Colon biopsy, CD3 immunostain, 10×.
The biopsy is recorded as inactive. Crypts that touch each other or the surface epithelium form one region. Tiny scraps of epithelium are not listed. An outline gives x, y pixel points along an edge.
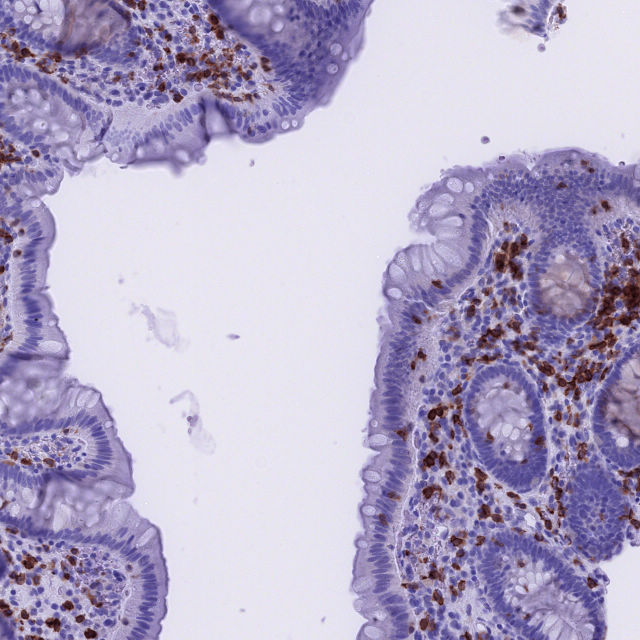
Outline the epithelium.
(374, 0) (203, 0) (207, 12) (261, 57) (268, 92) (248, 105) (203, 94) (141, 119) (134, 111) (102, 110) (24, 65) (0, 66) (0, 127) (43, 159) (36, 169) (0, 174) (0, 218) (19, 233) (15, 336) (0, 364) (0, 435) (62, 432) (87, 444) (84, 461) (72, 470) (35, 475) (0, 460) (0, 523) (32, 540) (100, 547) (122, 561) (129, 598) (113, 639) (160, 639) (170, 577) (160, 530) (130, 501) (131, 457) (95, 388) (67, 373) (69, 342) (47, 282) (56, 222) (43, 197) (58, 192) (64, 175) (102, 157) (173, 170) (204, 157) (217, 140) (255, 145) (299, 130) (363, 48)
(0, 0) (0, 29) (40, 51) (118, 67) (140, 59) (138, 28) (115, 0)
(502, 0) (510, 2) (508, 8) (499, 15) (508, 32) (523, 31) (538, 37) (545, 32) (548, 14) (555, 0)
(639, 165) (616, 166) (590, 152) (560, 149) (535, 161) (518, 157) (449, 170) (417, 201) (413, 223) (430, 240) (400, 250) (383, 275) (387, 318) (380, 324) (365, 444) (371, 453) (360, 474) (361, 530) (353, 541) (350, 587) (364, 619) (355, 639) (411, 639) (414, 630) (393, 536) (413, 476) (412, 393) (417, 376) (430, 366) (430, 331) (441, 310) (474, 277) (492, 228) (524, 219) (539, 233) (524, 297) (531, 336) (540, 348) (560, 347) (599, 304) (600, 216) (623, 209) (639, 216)
(490, 366) (469, 386) (464, 402) (467, 427) (489, 473) (514, 490) (525, 490) (541, 480) (548, 465) (543, 404) (521, 370)
(639, 341) (616, 361) (591, 414) (601, 452) (622, 468) (639, 465)
(595, 467) (579, 472) (569, 484) (566, 521) (581, 554) (606, 561) (622, 547) (633, 511) (615, 479)
(489, 541) (478, 569) (509, 626) (526, 639) (605, 639) (598, 598) (555, 549) (520, 529)
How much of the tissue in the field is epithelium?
About 60%.